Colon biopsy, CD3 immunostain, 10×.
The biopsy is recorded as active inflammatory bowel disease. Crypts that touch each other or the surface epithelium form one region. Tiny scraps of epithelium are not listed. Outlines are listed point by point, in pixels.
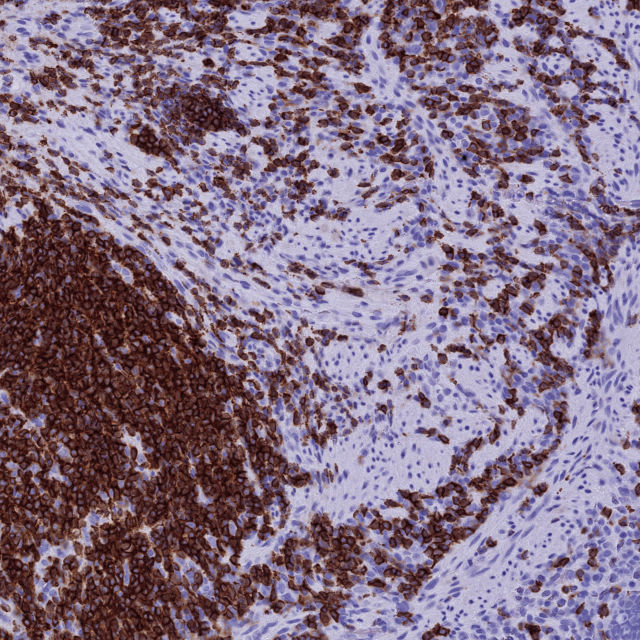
Epithelium makes up under 5% of the tissue, in 1 region, 1 cut by the border.
Epithelium:
639,594 624,595 611,605 608,618 611,639 639,639